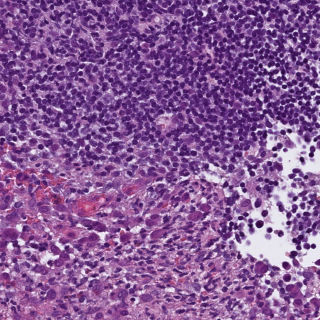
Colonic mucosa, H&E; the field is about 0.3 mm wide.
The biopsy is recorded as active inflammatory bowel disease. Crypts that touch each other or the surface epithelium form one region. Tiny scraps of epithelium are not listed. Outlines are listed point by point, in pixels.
There is no epithelium in this field.